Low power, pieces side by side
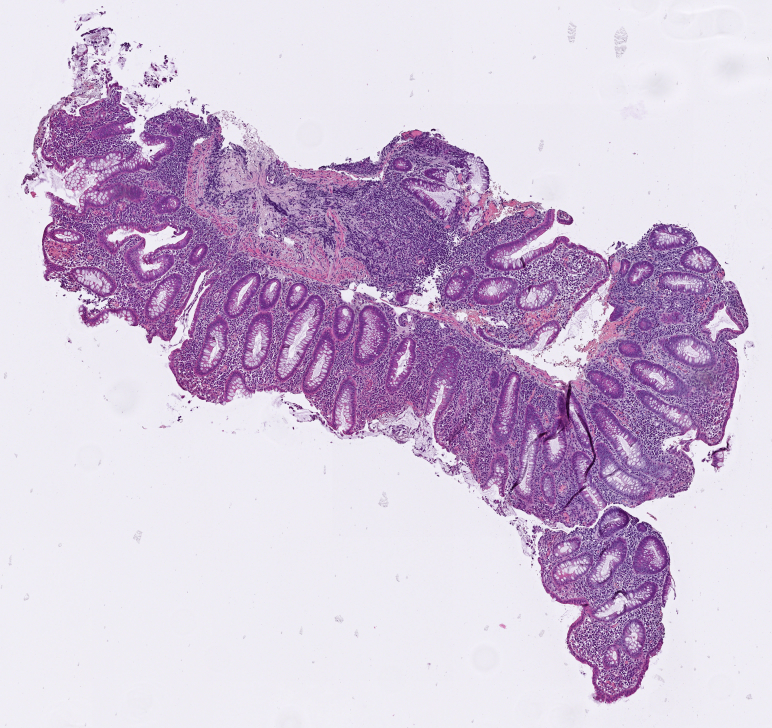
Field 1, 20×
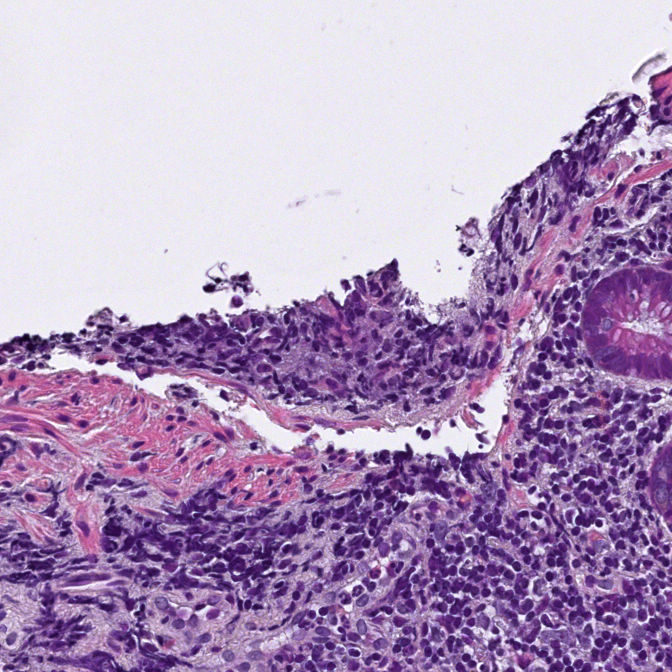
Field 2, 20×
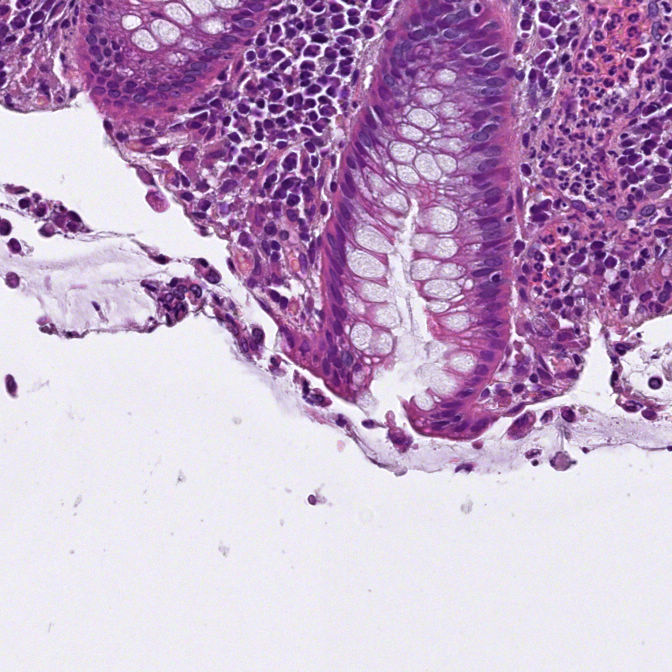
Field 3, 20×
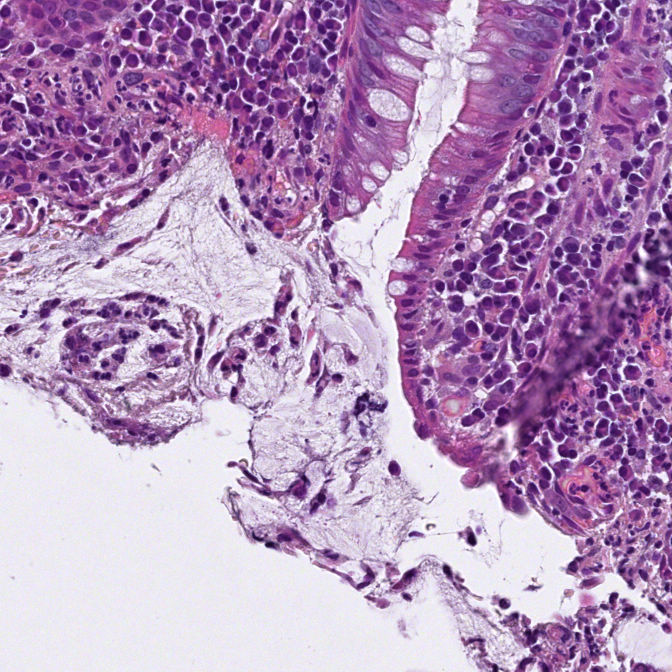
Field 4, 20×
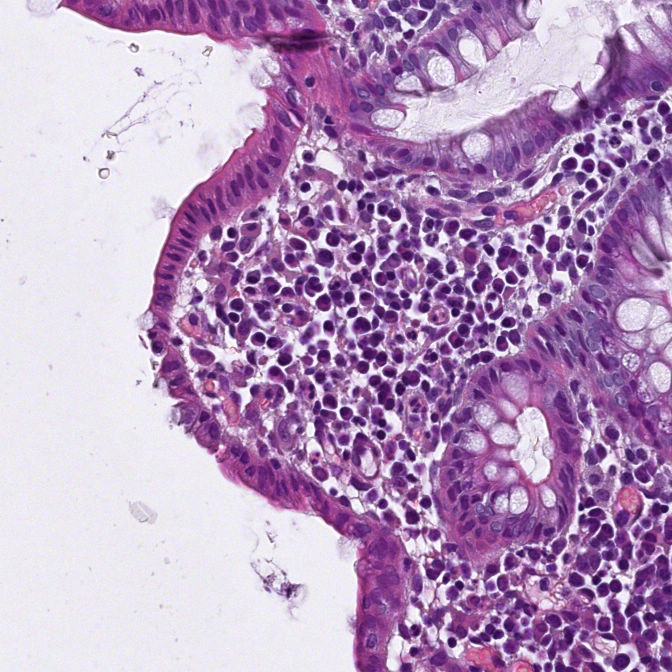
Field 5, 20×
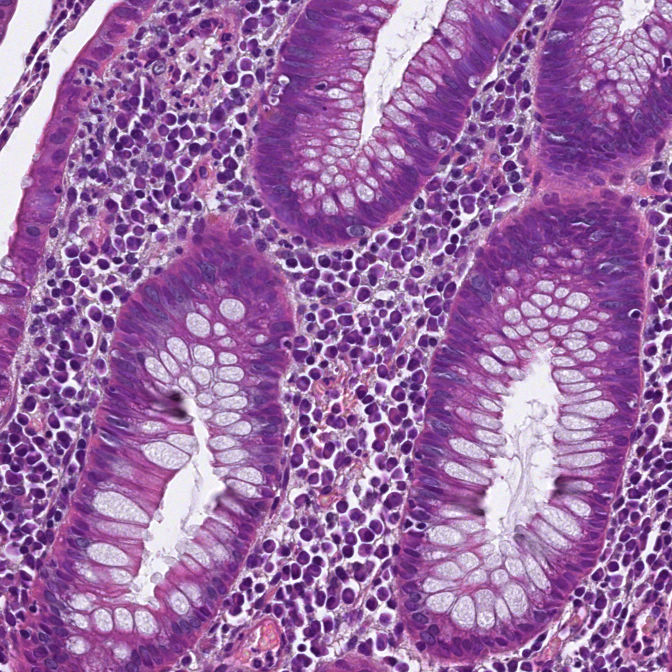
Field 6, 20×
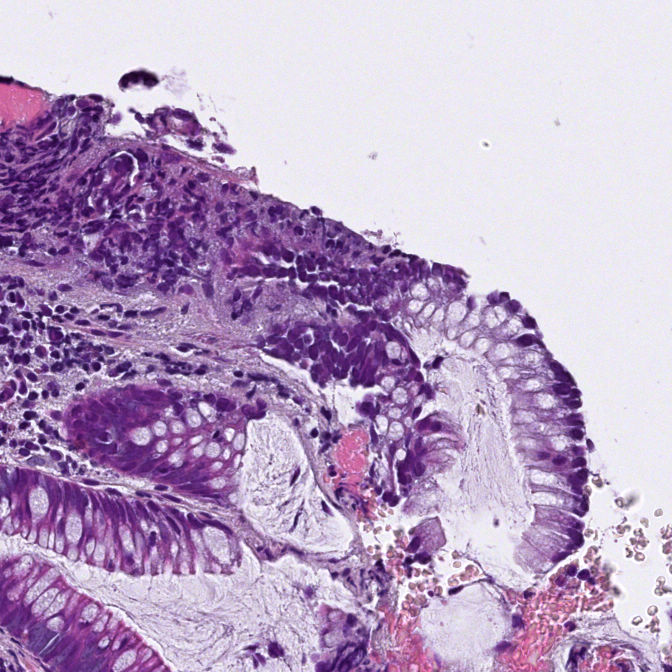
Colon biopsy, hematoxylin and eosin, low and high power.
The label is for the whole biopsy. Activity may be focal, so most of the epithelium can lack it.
Active colitis: neutrophils are present within the epithelium.